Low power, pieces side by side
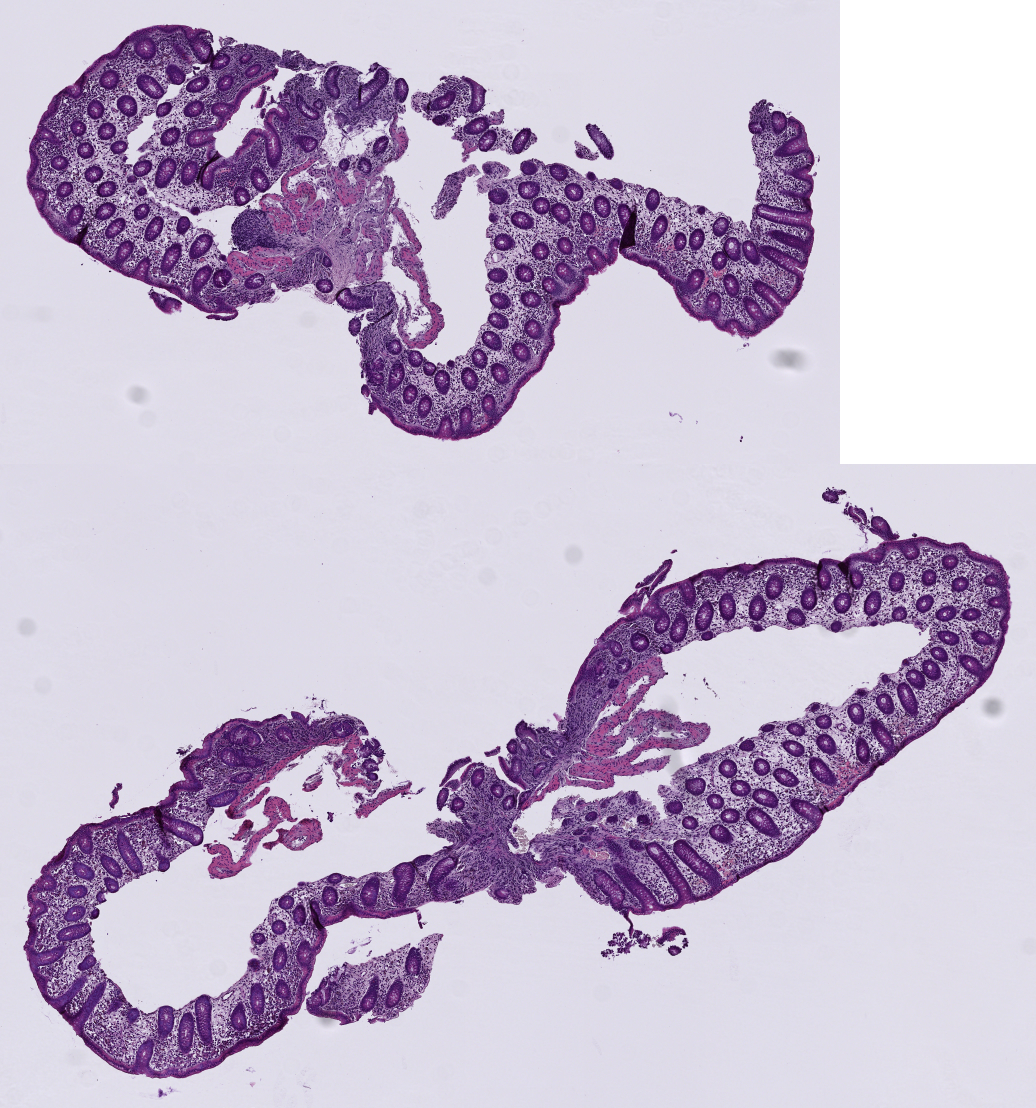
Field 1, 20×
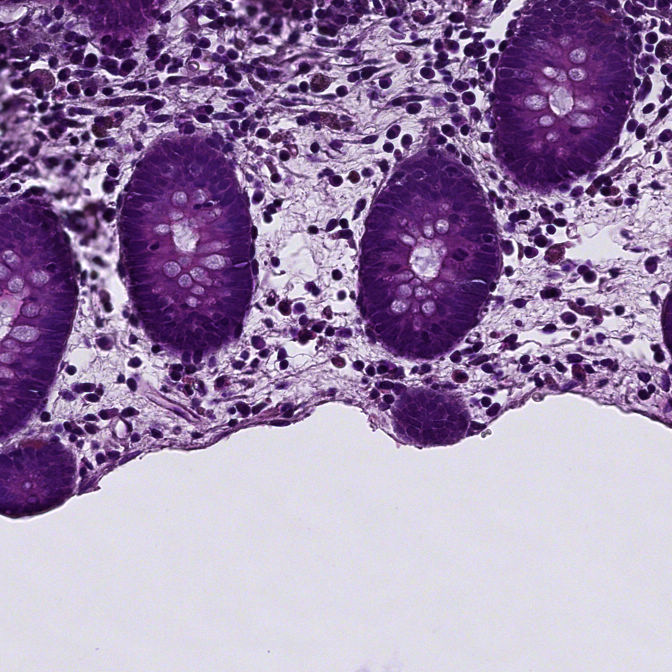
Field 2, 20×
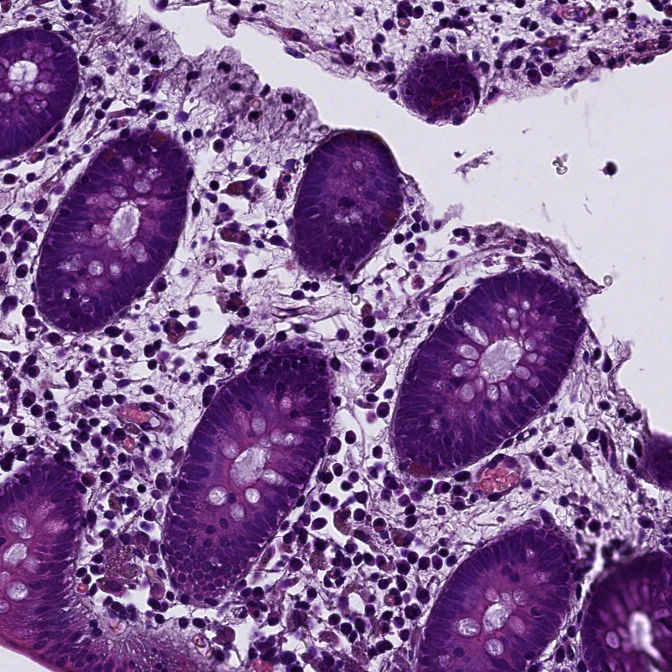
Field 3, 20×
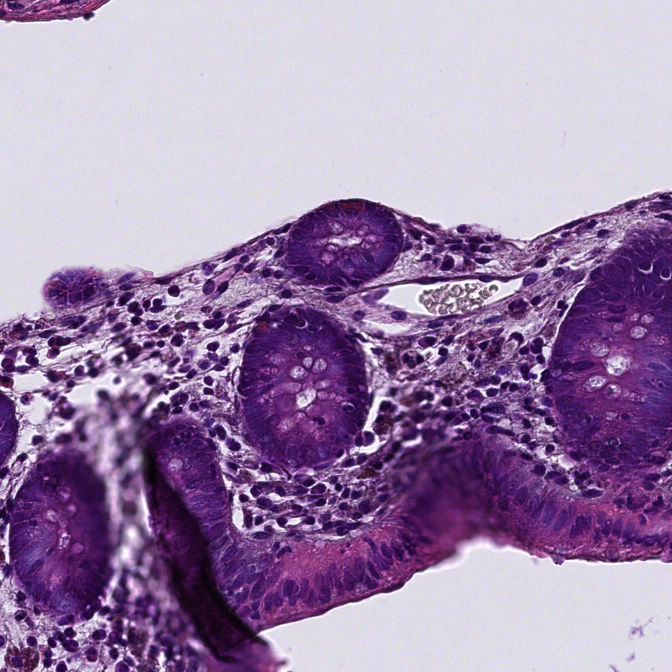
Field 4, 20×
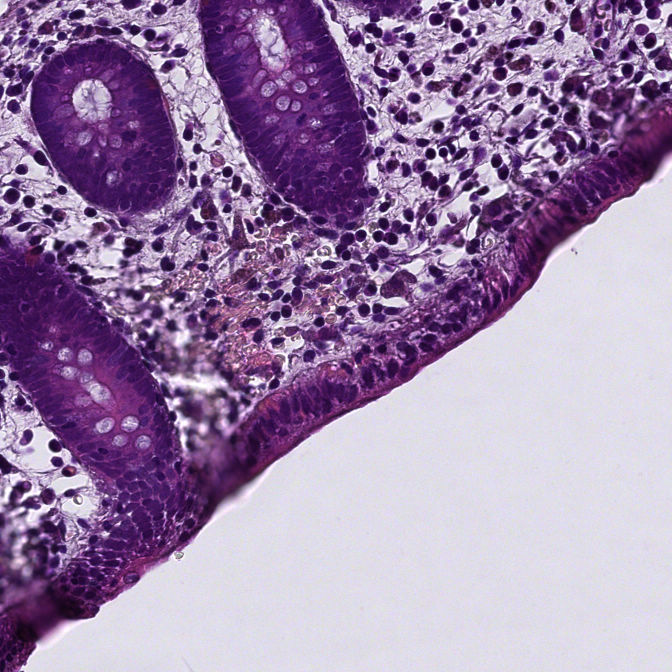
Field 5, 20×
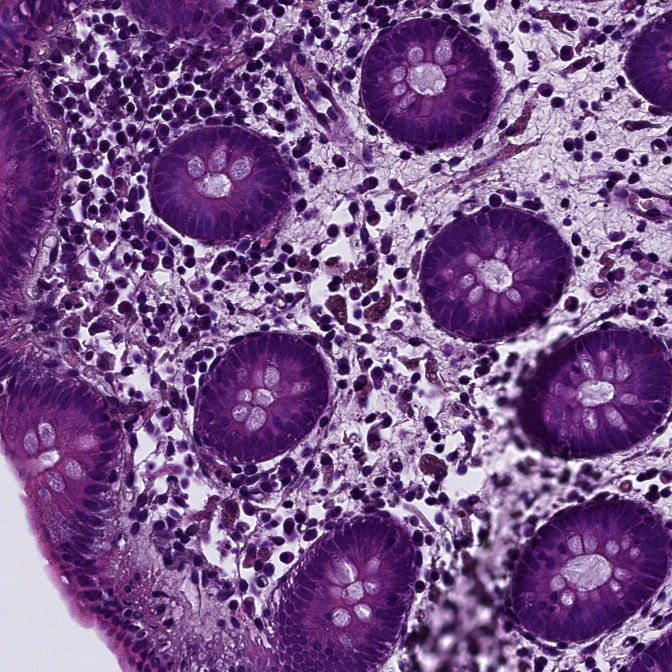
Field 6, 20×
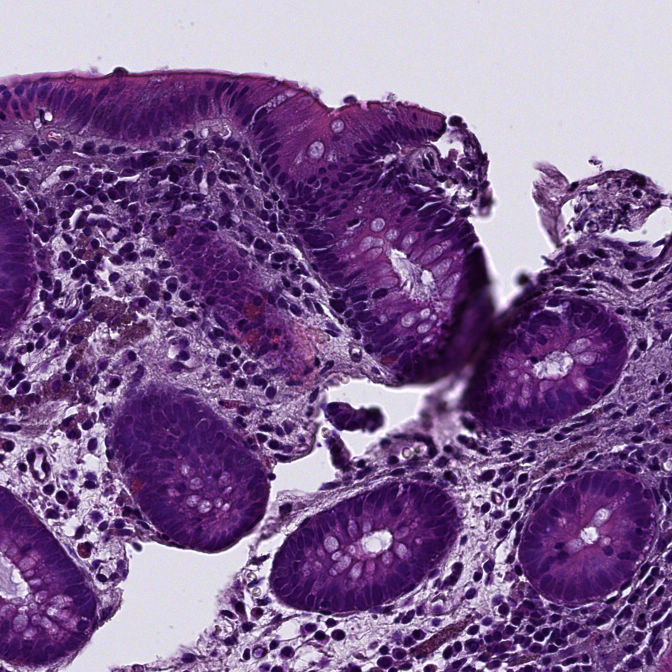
Colon biopsy, hematoxylin and eosin, low and high power.
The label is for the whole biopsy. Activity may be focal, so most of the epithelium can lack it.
Colonic mucosa without active inflammation.